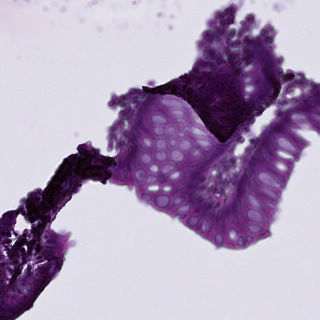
Colonic mucosa, H&E; the field is about 0.3 mm wide.
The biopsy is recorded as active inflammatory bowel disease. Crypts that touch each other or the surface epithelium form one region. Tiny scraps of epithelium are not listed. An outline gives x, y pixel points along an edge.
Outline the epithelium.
319,91 305,94 261,134 230,193 212,184 210,173 237,137 222,143 179,96 149,96 109,169 111,180 216,246 244,248 267,234 308,143 303,133 319,133
262,37 248,40 238,60 248,123 253,120 258,109 273,102 279,86 279,65 273,50
15,211 9,211 0,218 0,319 16,319 33,306 59,273 68,248 69,237 63,232 49,229 38,243 30,265 18,271 6,284 5,264 1,261 0,250 11,241 18,216
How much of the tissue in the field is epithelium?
About 55%.